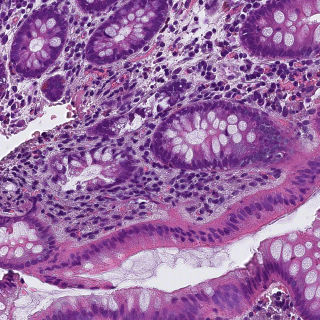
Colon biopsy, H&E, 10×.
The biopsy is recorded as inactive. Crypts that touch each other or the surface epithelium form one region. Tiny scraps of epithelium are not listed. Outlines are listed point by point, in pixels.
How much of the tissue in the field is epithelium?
About 55%.
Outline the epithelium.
319,106 315,136 307,142 265,113 224,100 182,107 159,125 151,151 175,169 284,172 278,185 242,198 215,219 195,222 169,211 74,246 32,213 0,213 0,269 7,272 0,280 0,319 16,319 16,301 26,286 23,275 60,288 92,291 60,298 28,319 236,319 273,286 291,295 304,319 319,319 319,210 305,230 265,239 243,266 173,292 141,286 118,289 95,277 143,250 233,245 319,193
51,7 36,10 15,34 10,60 14,70 24,78 35,79 46,73 65,47 68,23
60,75 56,75 48,79 41,89 46,97 52,102 56,102 59,100 65,90 65,80
187,82 183,79 169,82 123,115 107,118 92,127 86,139 95,143 94,147 62,151 54,155 49,161 53,181 63,184 90,169 97,169 96,175 84,183 87,192 109,193 127,183 138,167 134,156 125,148 107,146 106,143 133,132 169,111 186,92
76,2 85,12 90,14 98,14 110,9 123,0 76,0
171,0 130,0 94,32 85,49 86,58 106,66 133,57 158,33
241,28 241,44 257,58 300,60 319,56 319,21 309,20 319,14 319,0 273,0 253,11